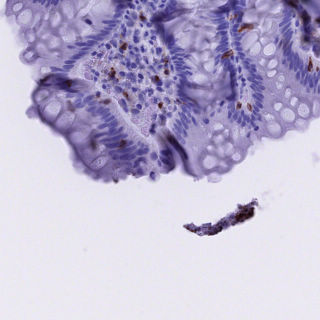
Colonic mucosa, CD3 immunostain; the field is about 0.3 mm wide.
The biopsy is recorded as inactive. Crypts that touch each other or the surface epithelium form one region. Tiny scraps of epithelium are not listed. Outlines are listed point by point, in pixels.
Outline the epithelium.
(5, 0) (20, 60) (36, 75) (31, 112) (97, 182) (177, 170) (221, 177) (257, 144) (319, 118) (319, 0) (167, 0) (152, 23) (170, 55) (177, 111) (154, 143) (79, 74) (134, 0)
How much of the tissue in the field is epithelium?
About 75%.